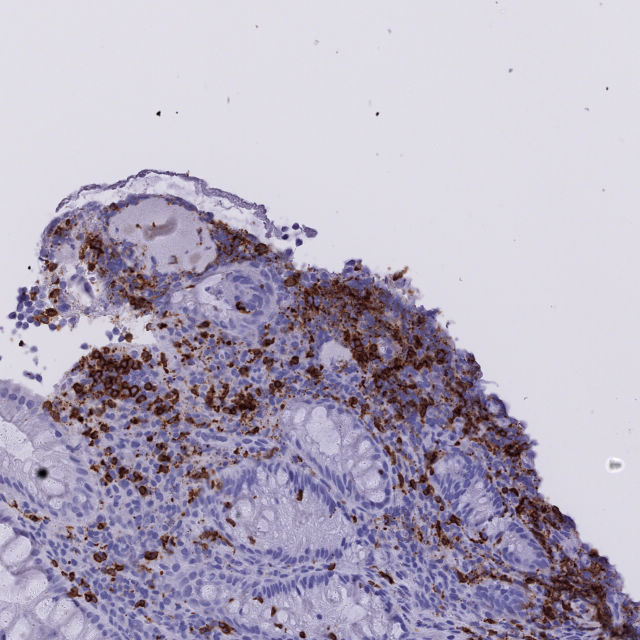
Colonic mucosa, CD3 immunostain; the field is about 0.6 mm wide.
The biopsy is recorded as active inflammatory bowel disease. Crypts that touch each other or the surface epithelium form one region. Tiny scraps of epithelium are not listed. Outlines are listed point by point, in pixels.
Epithelium:
(0, 378) (0, 421) (20, 435) (0, 445) (0, 639) (126, 639) (85, 604) (1, 499) (76, 523) (95, 512) (98, 489) (83, 446) (50, 401)
(274, 284) (261, 264) (233, 261) (170, 287) (159, 306) (167, 316) (198, 328) (243, 334) (275, 308)
(289, 397) (280, 407) (277, 424) (321, 478) (283, 461) (254, 456) (249, 465) (216, 475) (203, 488) (203, 510) (248, 554) (290, 567) (329, 563) (367, 571) (376, 557) (366, 530) (347, 518) (346, 508) (324, 483) (331, 483) (349, 502) (380, 511) (392, 500) (392, 478) (382, 451) (346, 406) (323, 398)
(444, 455) (432, 468) (430, 477) (464, 529) (516, 567) (548, 568) (547, 549) (532, 530) (516, 519) (479, 460) (459, 449)
(177, 576) (183, 601) (261, 639) (407, 639) (410, 635) (386, 591) (357, 574) (314, 573) (261, 581) (206, 567)
(471, 591) (478, 603) (497, 612) (520, 615) (528, 608) (527, 598) (520, 591) (506, 584) (480, 583) (475, 585)
Epithelium makes up about 30% of the tissue, in 6 regions, 2 cut by the border.